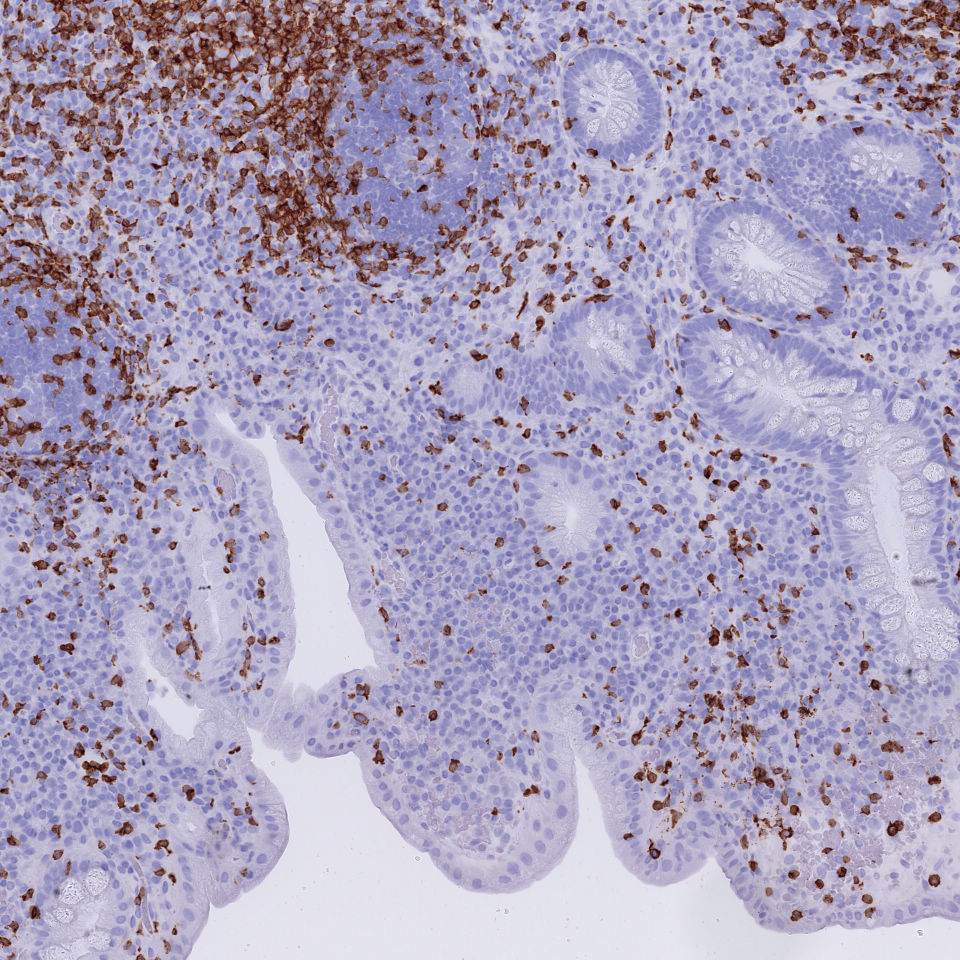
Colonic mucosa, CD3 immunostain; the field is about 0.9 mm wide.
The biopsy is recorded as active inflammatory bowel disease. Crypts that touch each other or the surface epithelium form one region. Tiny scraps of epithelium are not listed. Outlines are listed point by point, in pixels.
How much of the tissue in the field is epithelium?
About 25%.
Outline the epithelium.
593,45 574,55 560,81 564,128 589,162 634,167 663,141 664,96 639,59
765,140 758,168 772,194 837,243 926,251 943,232 945,169 904,127 845,120 814,138
710,203 694,225 693,269 731,314 699,315 676,334 686,393 731,440 821,468 835,554 878,680 897,697 948,700 959,685 959,592 941,404 811,337 842,319 844,269 815,237 753,197; excluding 880,466 885,467 897,481 902,502 901,511 909,530 906,537 906,558 911,575 908,581 910,593 905,591 892,567 878,527 873,500 873,478; excluding 750,244 752,243 763,254 765,258 773,261 781,267 777,270 766,269 761,265 758,265 752,268 745,259 745,255 750,248
660,357 636,303 598,295 564,306 540,350 505,348 440,372 435,389 461,416 562,419 576,402 594,409 619,404
191,399 191,432 200,447 240,481 261,529 263,592 269,615 265,668 256,688 232,688 232,678 247,653 247,630 216,528 199,512 183,530 180,552 190,629 200,645 200,662 193,670 183,668 161,642 157,619 151,614 133,615 114,626 120,661 117,679 141,724 168,755 198,771 208,770 222,758 229,761 244,785 259,834 243,847 216,845 208,820 198,808 187,803 170,811 168,843 175,859 179,912 159,959 187,959 210,907 226,905 260,883 288,845 290,826 284,799 252,761 249,729 291,761 303,752 318,759 351,752 359,760 373,805 410,846 427,851 449,879 469,890 521,891 563,861 579,820 579,759 618,857 650,885 665,887 683,881 713,857 737,898 769,930 804,934 834,926 876,929 934,917 959,922 959,893 919,894 901,903 875,900 830,906 806,916 784,914 761,892 739,840 708,810 685,821 667,842 655,844 640,763 603,733 585,694 572,681 548,683 536,703 546,778 527,826 499,865 484,870 461,863 459,853 428,828 388,766 357,739 330,740 325,735 328,714 349,691 392,679 401,669 400,638 389,622 370,558 342,502 323,482 282,418 241,406 220,389 204,389; excluding 144,652 147,653 155,670 167,680 176,694 186,704 200,710 198,720 192,729 193,735 187,739 183,735 176,733 149,703 155,686 153,681 146,676 139,663; excluding 265,426 275,434 279,456 323,519 342,564 350,607 375,664 339,674 317,690 305,685 294,689 286,681 296,650 287,538 274,504 268,462 246,442 262,437
536,454 518,474 526,522 555,565 594,560 607,546 615,519 611,484 583,460 557,451
0,523 0,582 22,579 31,571 32,561 20,542
111,862 84,854 48,870 27,915 22,959 115,958 131,938 133,906 129,885